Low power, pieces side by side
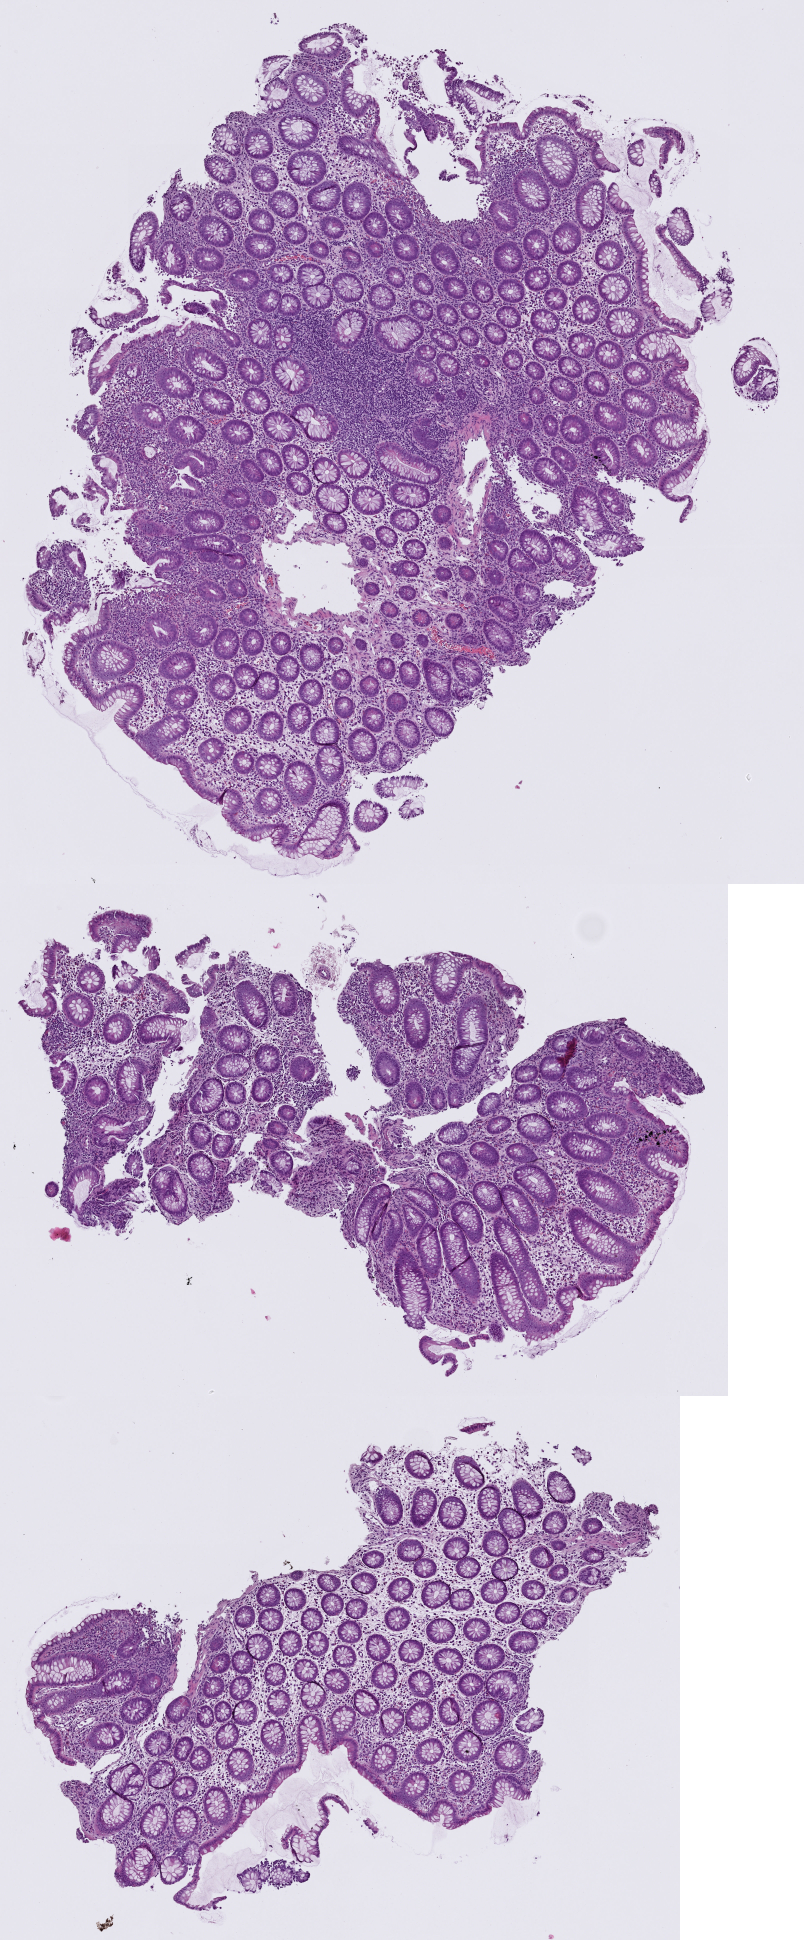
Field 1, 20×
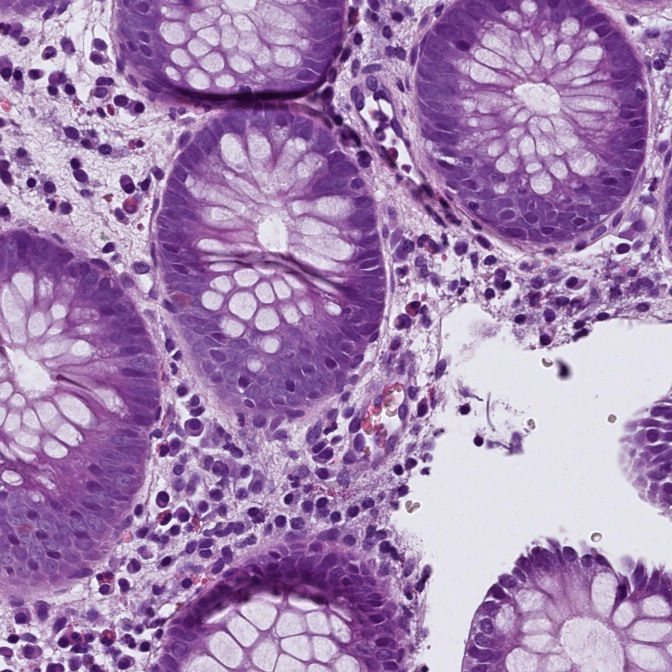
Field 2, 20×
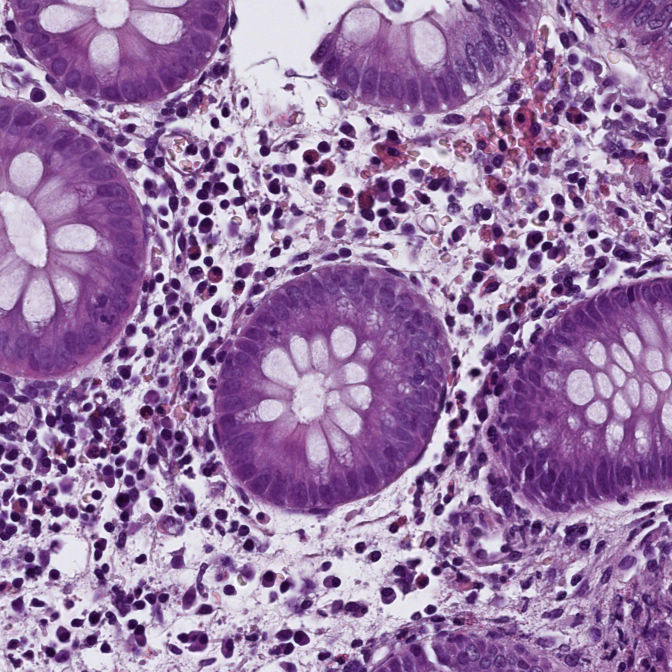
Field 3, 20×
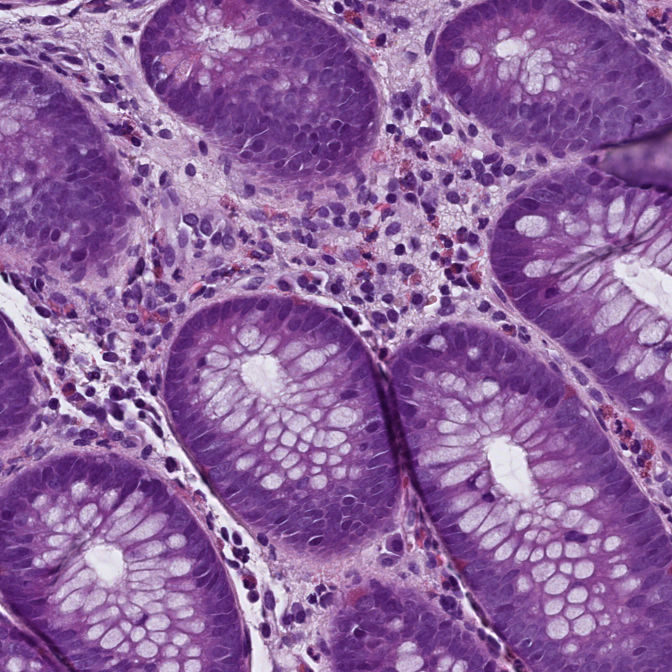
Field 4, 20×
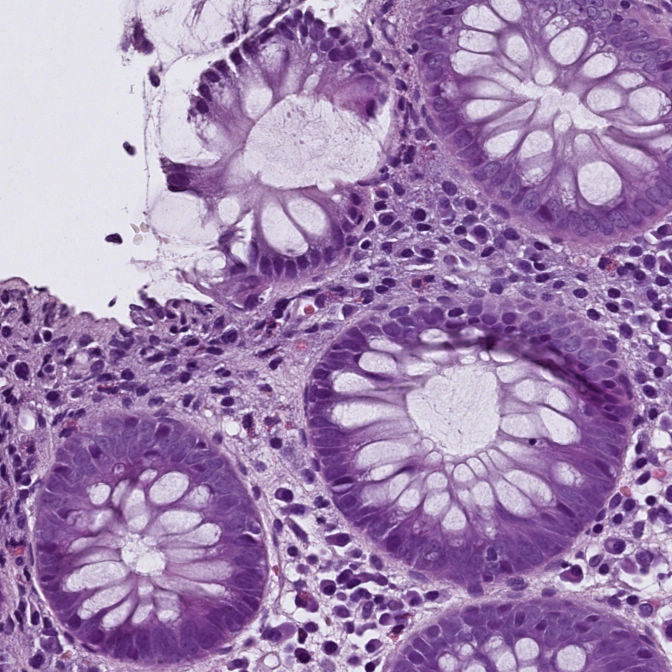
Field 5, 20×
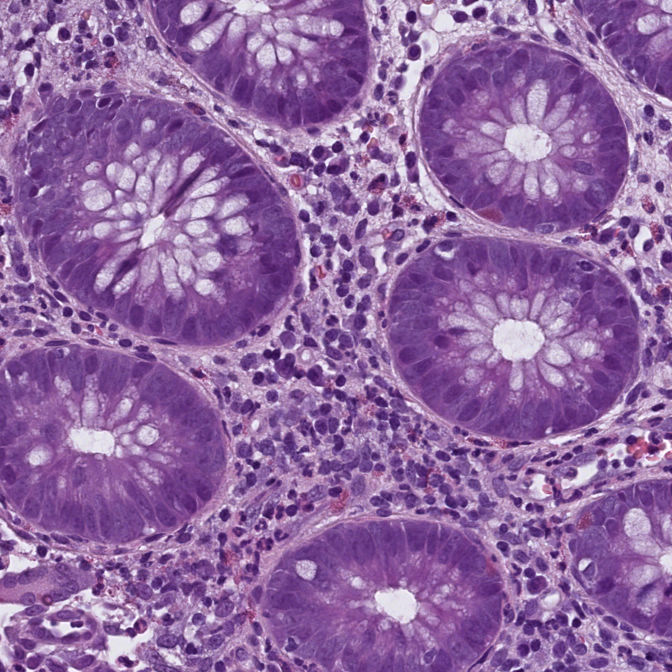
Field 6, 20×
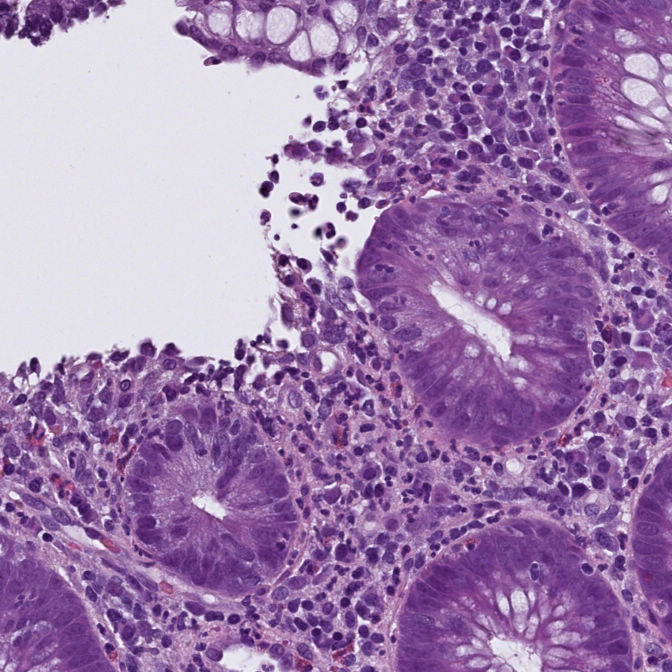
Colon biopsy, hematoxylin and eosin, low and high power.
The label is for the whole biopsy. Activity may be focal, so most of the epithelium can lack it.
Active colitis: neutrophils are present within the epithelium.